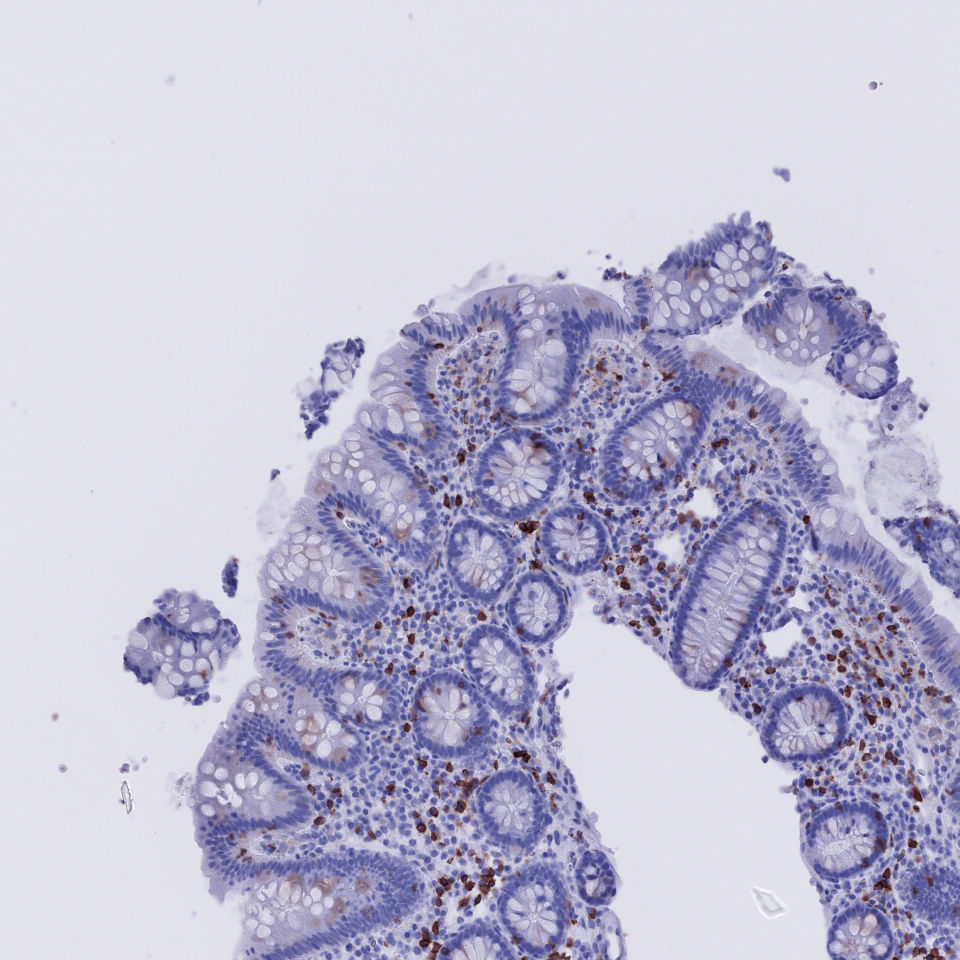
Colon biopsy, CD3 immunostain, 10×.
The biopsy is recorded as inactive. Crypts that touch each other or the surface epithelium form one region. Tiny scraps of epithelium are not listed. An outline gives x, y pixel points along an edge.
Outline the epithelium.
868,301 857,300 853,287 827,273 831,288 776,274 770,225 754,225 744,212 679,246 653,271 607,268 602,277 621,283 620,302 580,285 522,282 482,290 453,312 432,312 400,329 400,340 370,372 370,398 339,441 318,455 284,537 265,557 252,646 257,675 214,734 189,789 209,891 219,901 232,893 244,899 232,959 299,959 401,923 423,901 424,878 402,856 348,847 280,860 252,854 248,843 261,833 298,828 312,815 305,789 276,767 273,753 345,774 368,757 359,731 386,727 398,717 401,694 393,681 376,671 315,662 300,646 296,627 314,611 348,623 370,622 392,598 390,575 345,527 346,517 367,522 412,565 431,558 438,512 431,489 401,450 431,457 451,440 454,427 438,401 436,370 448,350 495,330 504,337 495,406 523,425 498,435 479,456 473,493 489,515 526,521 554,494 561,454 525,425 549,420 570,404 581,363 597,341 629,341 670,388 605,439 599,474 608,492 629,502 661,495 684,477 712,417 722,409 743,413 772,440 794,493 810,512 812,552 874,588 959,701 959,633 936,611 922,575 846,506 850,495 819,430 785,391 695,339 741,313 742,328 758,347 796,367 826,361 839,385 873,401 896,384 899,357 871,318
359,338 336,343 323,355 319,387 302,397 299,407 299,417 304,422 306,439 310,440 317,430 328,424 332,404 339,400 345,392 344,389 356,378 365,353 365,347
565,506 545,519 540,532 541,546 557,568 571,576 580,576 593,570 604,558 607,535 594,514 580,506
774,504 757,501 700,555 677,607 670,647 672,668 688,688 709,691 718,685 767,601 788,538 786,516
171,588 129,635 123,666 160,694 196,699 237,648 239,634 212,602
489,625 474,630 463,648 465,665 481,690 453,671 437,672 418,686 411,709 414,734 422,747 469,766 479,765 490,755 492,727 484,698 502,715 526,716 537,692 527,653 505,632
465,519 448,536 447,569 456,586 468,598 480,603 491,603 500,596 513,577 517,555 503,533 475,519
531,572 518,581 507,604 507,615 524,641 543,644 561,632 568,617 568,604 562,588 550,576
915,518 901,530 932,578 959,599 959,524 933,517
827,687 805,684 774,700 761,734 773,759 818,763 842,747 847,714 840,698
959,764 946,792 947,808 952,814 959,817
495,774 483,785 477,797 478,814 496,843 508,849 526,851 545,832 545,799 526,774 515,769
534,862 507,879 497,906 500,921 516,945 530,955 543,956 562,944 570,902 561,869
587,853 582,857 575,871 574,879 577,891 581,898 590,905 607,905 617,892 615,868 604,854
876,809 864,803 846,802 827,808 813,819 805,831 802,855 821,879 851,879 868,869 887,846 888,828
908,864 897,884 902,901 928,921 959,923 959,870 926,866 912,872
439,959 518,959 506,941 484,923 473,923 459,932 444,946
834,919 826,940 826,950 831,959 890,957 895,938 889,922 880,911 866,904 856,904
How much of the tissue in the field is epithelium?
About 55%.